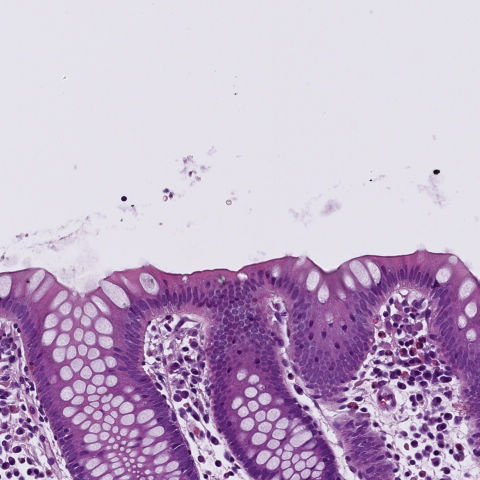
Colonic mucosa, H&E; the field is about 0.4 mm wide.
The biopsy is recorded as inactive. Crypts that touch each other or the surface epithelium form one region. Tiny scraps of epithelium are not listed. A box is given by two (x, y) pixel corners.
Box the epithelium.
(0, 250)-(479, 479)
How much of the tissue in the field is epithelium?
About 65%.